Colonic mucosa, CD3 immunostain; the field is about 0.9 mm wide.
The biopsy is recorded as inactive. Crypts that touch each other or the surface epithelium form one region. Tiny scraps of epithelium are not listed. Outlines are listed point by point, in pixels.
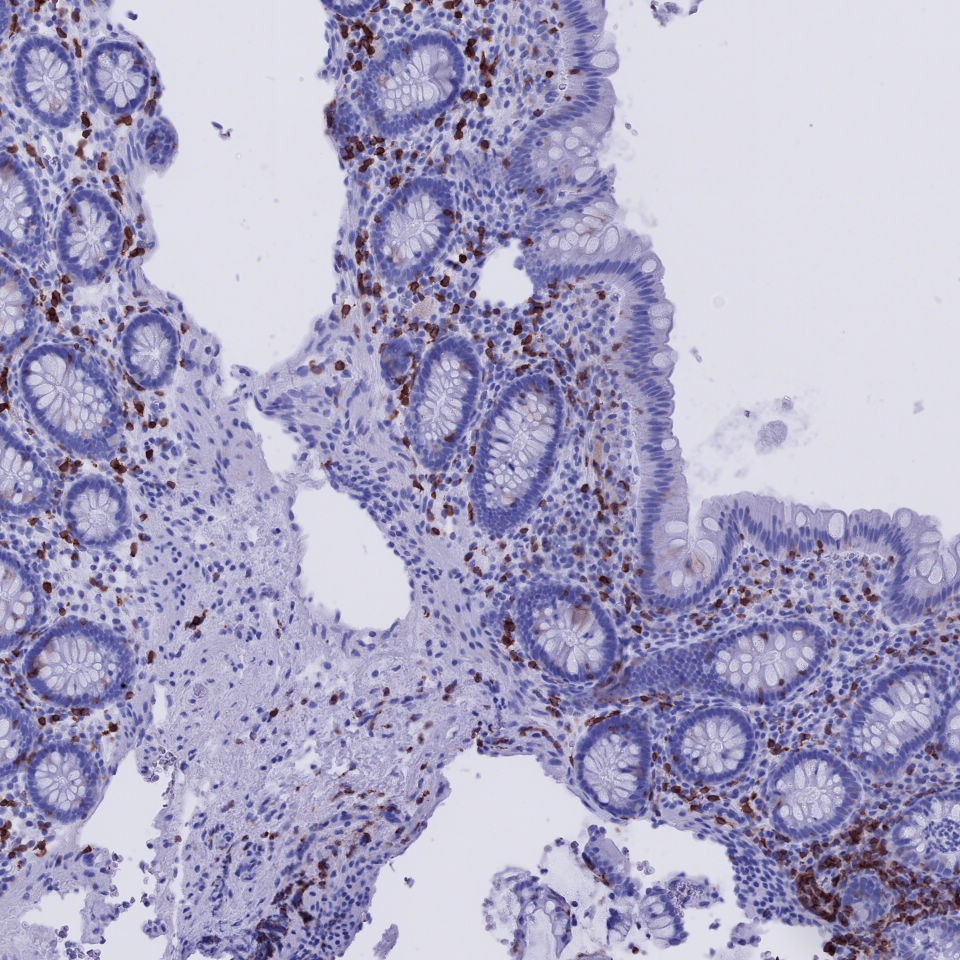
Epithelium:
(31, 38) (16, 55) (10, 86) (19, 91) (26, 108) (39, 122) (52, 128) (67, 127) (80, 106) (74, 64) (57, 42) (45, 36)
(100, 44) (88, 59) (88, 83) (95, 100) (111, 115) (127, 115) (145, 99) (150, 85) (150, 70) (143, 54) (134, 46) (118, 41)
(164, 119) (154, 121) (146, 129) (143, 139) (145, 162) (155, 171) (165, 170) (172, 163) (178, 149) (176, 131) (170, 122)
(328, 10) (345, 17) (352, 17) (365, 11) (370, 7) (375, 0) (320, 0)
(445, 35) (429, 32) (397, 41) (368, 65) (359, 81) (358, 102) (379, 134) (411, 134) (455, 102) (465, 62)
(550, 0) (563, 31) (568, 88) (561, 103) (516, 140) (502, 168) (507, 185) (541, 205) (519, 232) (518, 265) (533, 290) (604, 279) (623, 294) (614, 352) (635, 414) (635, 576) (645, 600) (658, 613) (696, 608) (720, 585) (738, 549) (751, 543) (788, 559) (850, 550) (879, 554) (893, 563) (885, 615) (898, 624) (932, 615) (959, 593) (959, 534) (947, 543) (929, 517) (910, 508) (847, 513) (744, 491) (712, 497) (691, 519) (686, 461) (672, 417) (675, 306) (651, 243) (616, 222) (615, 173) (599, 158) (615, 118) (610, 77) (620, 63) (605, 34) (606, 0)
(1, 154) (0, 246) (17, 257) (32, 257) (44, 236) (40, 201) (30, 174) (13, 157)
(83, 189) (70, 198) (61, 214) (56, 245) (68, 273) (90, 285) (110, 269) (119, 254) (123, 234) (111, 203) (100, 193)
(439, 179) (418, 176) (406, 183) (374, 218) (370, 244) (377, 272) (394, 286) (420, 277) (449, 238) (454, 202) (450, 189)
(0, 258) (0, 355) (11, 355) (37, 326) (38, 300) (23, 274)
(31, 352) (21, 367) (20, 389) (37, 425) (78, 455) (105, 458) (123, 424) (123, 410) (103, 371) (66, 346) (47, 344)
(148, 313) (128, 325) (121, 350) (126, 367) (138, 383) (147, 389) (158, 389) (168, 384) (174, 374) (179, 339) (167, 319)
(403, 339) (392, 339) (384, 343) (379, 350) (380, 372) (387, 383) (402, 374) (411, 360) (412, 350)
(462, 338) (450, 338) (427, 353) (407, 404) (409, 442) (421, 464) (433, 471) (452, 456) (479, 392) (480, 363)
(545, 375) (530, 375) (505, 388) (482, 424) (468, 487) (475, 517) (491, 533) (522, 523) (554, 472) (564, 402) (558, 385)
(0, 422) (0, 510) (20, 516) (38, 513) (49, 500) (48, 472) (31, 450)
(90, 476) (69, 490) (63, 516) (77, 541) (94, 549) (112, 548) (130, 532) (130, 508) (115, 485) (103, 477)
(0, 549) (0, 651) (14, 648) (30, 632) (41, 615) (43, 601) (37, 578) (13, 554)
(27, 655) (24, 669) (30, 685) (43, 699) (61, 707) (100, 708) (120, 698) (134, 681) (135, 664) (126, 641) (85, 619) (60, 622)
(526, 587) (515, 604) (516, 627) (533, 658) (568, 682) (605, 676) (616, 659) (617, 636) (604, 608) (575, 586) (543, 582)
(826, 635) (803, 620) (756, 622) (717, 639) (636, 659) (605, 693) (624, 698) (687, 690) (770, 705) (811, 678) (825, 657)
(0, 702) (0, 780) (14, 776) (27, 758) (35, 728) (19, 709)
(61, 741) (47, 745) (31, 758) (26, 788) (40, 811) (69, 824) (85, 819) (95, 808) (99, 773) (84, 748)
(611, 717) (594, 726) (580, 742) (575, 757) (576, 777) (583, 792) (601, 810) (618, 818) (632, 818) (648, 794) (649, 735) (635, 718)
(739, 711) (713, 707) (697, 711) (679, 723) (668, 748) (675, 768) (685, 780) (717, 784) (736, 776) (747, 765) (755, 739) (749, 721)
(822, 750) (791, 754) (768, 779) (772, 824) (794, 840) (816, 838) (837, 828) (860, 794) (850, 771)
(942, 671) (918, 663) (900, 667) (856, 703) (842, 744) (857, 767) (875, 777) (895, 777) (930, 740) (943, 759) (959, 765) (959, 685) (950, 692)
(526, 877) (523, 881) (517, 882) (512, 890) (517, 895) (521, 908) (516, 918) (517, 928) (513, 933) (514, 941) (511, 944) (511, 952) (520, 959) (526, 953) (531, 930) (537, 928) (541, 923) (545, 923) (553, 941) (551, 946) (553, 953) (558, 956) (563, 953) (572, 939) (573, 919) (571, 911) (559, 893) (546, 884) (540, 883) (533, 876)
(592, 830) (582, 854) (584, 865) (610, 891) (614, 901) (626, 908) (624, 912) (612, 911) (606, 922) (607, 932) (627, 932) (635, 909) (659, 948) (681, 944) (686, 937) (684, 924) (668, 893) (657, 884) (645, 886) (640, 877) (632, 874) (632, 864) (619, 847) (598, 828)
(659, 799) (660, 818) (669, 826) (681, 831) (691, 830) (698, 840) (709, 837) (725, 848) (734, 872) (735, 903) (751, 920) (749, 923) (739, 921) (732, 927) (726, 944) (728, 949) (757, 947) (761, 941) (762, 931) (757, 928) (760, 923) (822, 925) (815, 914) (801, 904) (786, 874) (750, 836) (721, 820) (682, 809) (666, 796)
(869, 878) (864, 877) (855, 880) (842, 895) (840, 901) (841, 918) (849, 927) (866, 928) (882, 917) (885, 912) (885, 893) (878, 884)
(959, 791) (930, 794) (896, 817) (891, 842) (902, 862) (928, 873) (959, 875)
(959, 921) (935, 919) (914, 926) (900, 939) (897, 946) (899, 958) (959, 959)
Epithelium makes up about 35% of the tissue, in 33 regions, 11 cut by the border.